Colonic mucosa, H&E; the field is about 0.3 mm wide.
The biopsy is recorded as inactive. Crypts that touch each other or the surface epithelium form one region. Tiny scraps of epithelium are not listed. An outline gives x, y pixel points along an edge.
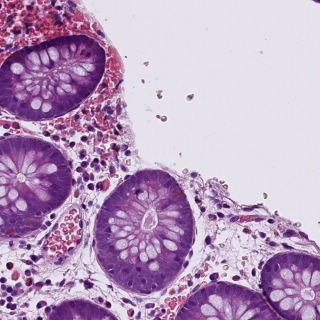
Epithelium makes up about 45% of the tissue, in 5 regions, 4 cut by the border.
Epithelium:
105,51 85,34 51,35 25,46 0,68 0,106 29,122 64,115 95,91 107,63
53,144 28,136 0,139 0,238 20,238 38,230 70,195 73,173 66,155
162,170 144,169 127,177 106,199 95,221 100,266 110,280 133,294 147,295 171,284 196,235 185,192
319,258 279,253 264,266 258,291 230,282 205,286 176,319 319,319
48,319 118,319 118,318 101,306 84,299 67,300 57,306